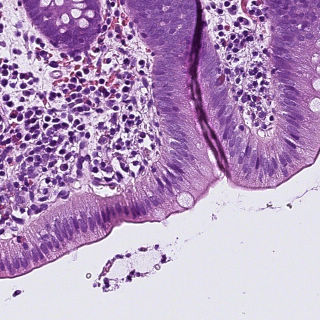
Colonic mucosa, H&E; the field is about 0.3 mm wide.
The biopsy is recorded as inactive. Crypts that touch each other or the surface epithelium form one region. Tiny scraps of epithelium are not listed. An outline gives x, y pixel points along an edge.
Epithelium:
(319, 0) (265, 0) (276, 95) (269, 138) (252, 132) (233, 104) (200, 0) (124, 0) (153, 58) (159, 158) (122, 192) (76, 194) (2, 243) (0, 279) (29, 273) (123, 223) (187, 211) (223, 178) (265, 190) (310, 166) (319, 153)
(21, 0) (35, 28) (60, 50) (76, 54) (87, 51) (102, 30) (99, 0)
Epithelium makes up about 50% of the tissue, in 2 regions, 2 cut by the border.